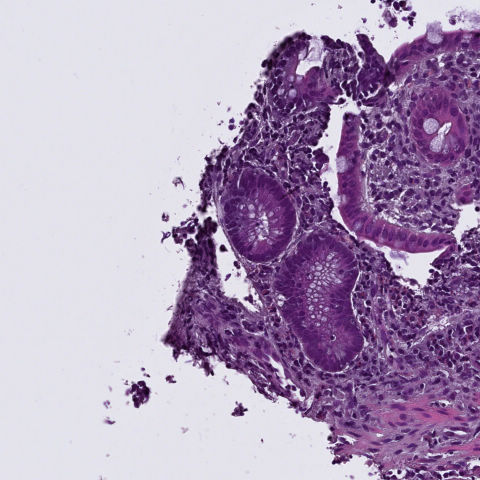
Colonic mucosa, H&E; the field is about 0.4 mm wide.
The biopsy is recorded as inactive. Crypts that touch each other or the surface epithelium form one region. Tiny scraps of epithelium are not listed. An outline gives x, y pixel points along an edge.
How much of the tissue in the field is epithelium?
About 25%.
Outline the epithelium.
303,34 288,38 269,62 268,96 283,113 325,108 343,94 336,77 322,67 313,66 304,75 296,73 298,63 309,52 309,38
347,114 341,121 335,164 338,208 348,228 356,235 396,252 424,254 437,251 443,260 451,257 457,246 451,236 417,232 380,217 370,206 363,182 360,127 357,118
479,30 445,31 439,26 431,26 423,35 404,44 387,61 368,37 360,34 358,41 362,51 359,56 364,64 357,76 358,98 368,107 375,106 392,83 424,59 446,52 479,52
429,89 416,104 411,134 422,156 447,166 464,153 469,128 459,107 445,92
246,171 231,181 223,196 222,225 236,251 261,264 286,248 297,214 279,183 264,173
318,232 284,261 275,276 274,291 283,317 310,359 335,372 347,366 364,344 352,304 358,263 338,239